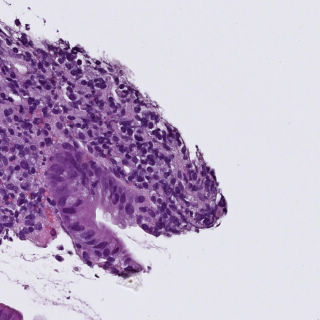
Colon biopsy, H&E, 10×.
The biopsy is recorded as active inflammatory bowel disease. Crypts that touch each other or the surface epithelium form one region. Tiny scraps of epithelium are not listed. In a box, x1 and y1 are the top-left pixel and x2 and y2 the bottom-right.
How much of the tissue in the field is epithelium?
About 20%.
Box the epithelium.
x1=46 y1=146 x2=157 y2=278